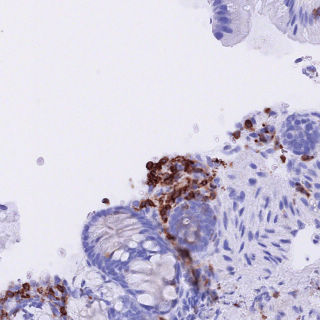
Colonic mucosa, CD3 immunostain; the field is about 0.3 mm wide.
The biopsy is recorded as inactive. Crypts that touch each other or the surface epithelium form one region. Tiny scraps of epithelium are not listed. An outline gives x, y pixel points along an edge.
Epithelium:
(210, 0) (212, 33) (225, 47) (238, 44) (251, 31) (258, 1) (273, 11) (276, 28) (294, 40) (319, 36) (319, 0) (312, 5) (298, 0)
(289, 117) (283, 126) (283, 139) (286, 144) (297, 152) (312, 151) (319, 145) (319, 131) (317, 127) (306, 117) (299, 115)
(0, 203) (0, 223) (8, 228) (18, 227) (19, 214) (13, 204) (9, 202)
(214, 209) (203, 199) (181, 205) (169, 225) (170, 243) (134, 207) (118, 205) (93, 214) (82, 230) (84, 254) (67, 300) (72, 317) (187, 319) (200, 292) (174, 249) (184, 253) (205, 249) (218, 228)
(11, 299) (12, 314) (21, 319) (67, 319) (57, 303) (50, 297) (44, 298) (35, 294) (23, 293) (14, 295)
Epithelium makes up about 40% of the tissue, in 5 regions, 5 cut by the border.